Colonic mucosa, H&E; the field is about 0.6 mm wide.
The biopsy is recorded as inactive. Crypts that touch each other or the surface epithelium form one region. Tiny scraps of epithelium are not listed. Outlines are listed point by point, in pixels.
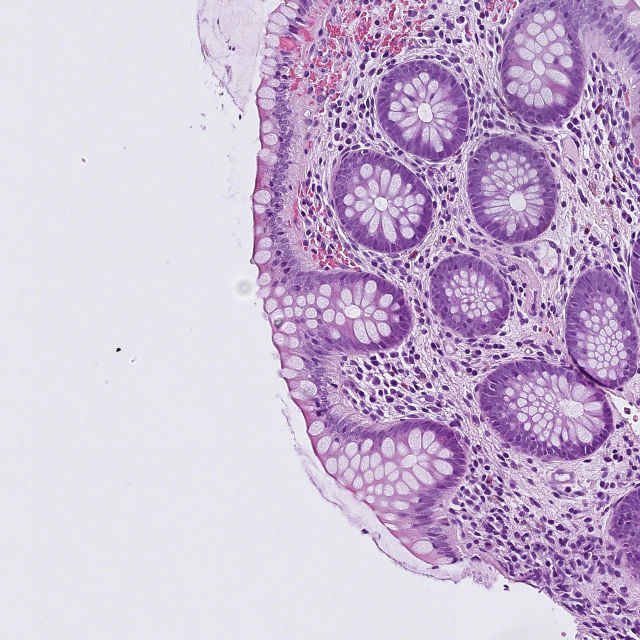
Epithelium makes up about 45% of the tissue, in 9 regions, 5 cut by the border.
Epithelium:
(282, 0) (273, 11) (286, 23) (263, 60) (269, 71) (255, 95) (260, 147) (270, 155) (257, 158) (251, 196) (252, 261) (259, 287) (267, 292) (263, 302) (282, 368) (293, 373) (285, 380) (327, 476) (360, 497) (415, 557) (452, 565) (460, 555) (443, 507) (468, 463) (458, 434) (422, 418) (366, 423) (352, 412) (339, 412) (331, 401) (334, 358) (399, 346) (414, 318) (393, 283) (362, 271) (313, 270) (293, 240) (286, 203) (297, 134) (289, 95) (302, 48) (330, 0)
(406, 62) (383, 79) (376, 101) (377, 116) (399, 147) (430, 161) (441, 161) (466, 140) (470, 112) (465, 94) (444, 67) (424, 60)
(526, 0) (508, 27) (498, 65) (509, 111) (535, 126) (562, 123) (579, 103) (586, 81) (587, 59) (581, 41) (585, 37) (613, 56) (630, 81) (631, 129) (639, 155) (637, 3)
(345, 156) (331, 180) (333, 205) (343, 229) (365, 247) (390, 255) (420, 244) (434, 216) (428, 188) (405, 166) (379, 152) (360, 150)
(442, 261) (430, 278) (431, 301) (442, 322) (453, 332) (468, 338) (495, 334) (504, 324) (512, 305) (501, 276) (489, 264) (470, 255) (461, 254)
(495, 136) (468, 162) (468, 203) (478, 225) (491, 237) (511, 245) (540, 236) (556, 214) (555, 176) (545, 155) (530, 144)
(639, 234) (631, 251) (631, 285) (635, 292) (639, 312)
(602, 270) (590, 270) (577, 280) (565, 309) (564, 338) (571, 367) (535, 359) (511, 361) (478, 387) (487, 423) (519, 453) (543, 462) (572, 462) (595, 453) (613, 432) (615, 419) (605, 391) (623, 386) (635, 375) (639, 339) (628, 295)
(639, 488) (621, 501) (609, 523) (609, 532) (625, 558) (625, 566) (639, 583)